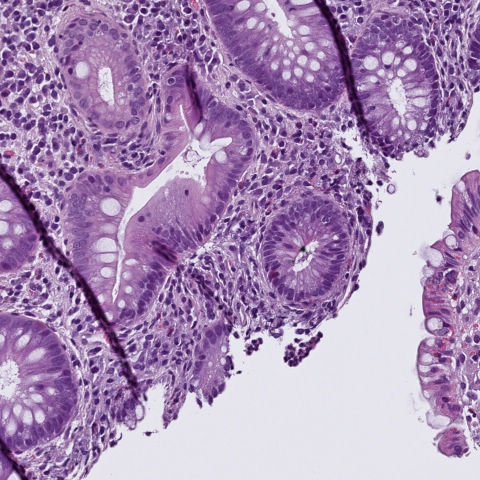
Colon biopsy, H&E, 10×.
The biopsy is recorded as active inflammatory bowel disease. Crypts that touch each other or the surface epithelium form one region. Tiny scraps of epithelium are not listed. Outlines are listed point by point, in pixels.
Epithelium makes up about 45% of the tissue, in 10 regions, 5 cut by the border.
Epithelium:
(80, 8) (58, 29) (59, 62) (70, 94) (93, 124) (111, 132) (135, 128) (148, 109) (147, 82) (126, 32) (105, 12)
(187, 65) (165, 82) (146, 168) (85, 173) (66, 201) (71, 273) (109, 329) (149, 311) (170, 271) (209, 241) (254, 160) (250, 123); excluding (230, 139) (229, 143) (219, 146) (210, 156) (201, 180) (177, 176) (163, 186) (129, 220) (124, 228) (122, 227) (126, 210) (133, 198) (134, 189) (142, 189) (148, 186) (194, 140) (198, 142) (206, 141) (212, 144) (219, 139)
(203, 0) (236, 67) (282, 105) (316, 114) (346, 94) (363, 134) (395, 158) (434, 133) (440, 78) (413, 19) (375, 17) (350, 55) (325, 0) (275, 0) (290, 37) (263, 0)
(479, 6) (479, 20) (469, 39) (467, 76) (476, 88) (479, 87)
(0, 160) (0, 274) (33, 260) (44, 227) (36, 207)
(320, 196) (297, 200) (271, 221) (261, 243) (267, 280) (282, 299) (294, 305) (309, 304) (330, 293) (351, 261) (351, 240) (342, 214) (332, 201)
(479, 171) (463, 176) (453, 187) (450, 223) (445, 235) (431, 247) (422, 271) (423, 327) (427, 335) (417, 350) (416, 369) (421, 393) (434, 414) (448, 421) (438, 445) (447, 457) (459, 458) (469, 448) (459, 428) (463, 409) (454, 368) (453, 295) (460, 272) (479, 238)
(0, 314) (0, 373) (12, 361) (19, 379) (10, 398) (0, 394) (0, 479) (30, 479) (13, 455) (59, 436) (80, 393) (64, 347) (46, 324)
(223, 321) (215, 323) (204, 333) (194, 352) (191, 387) (207, 400) (223, 392) (233, 367) (230, 354) (233, 329)
(136, 395) (127, 397) (123, 404) (116, 411) (116, 418) (122, 422) (129, 430) (135, 429) (139, 420) (144, 416) (144, 409) (141, 400)